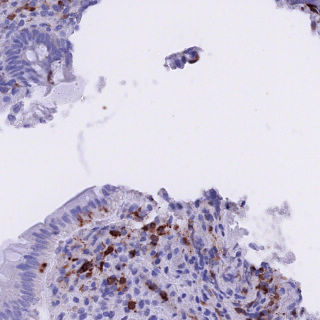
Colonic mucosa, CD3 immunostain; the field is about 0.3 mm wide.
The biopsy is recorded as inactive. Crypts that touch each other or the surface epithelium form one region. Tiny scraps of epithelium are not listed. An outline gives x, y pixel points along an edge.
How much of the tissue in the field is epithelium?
About 25%.
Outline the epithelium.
23,29 7,41 3,49 5,71 19,87 35,86 50,95 53,87 73,78 71,48 45,30
198,48 194,45 171,53 165,57 163,65 167,69 182,69 186,64 192,64 199,55
136,192 124,185 110,183 89,187 44,221 32,225 17,241 6,247 0,254 0,319 36,319 44,277 51,269 52,252 60,239 112,214 124,199 135,198